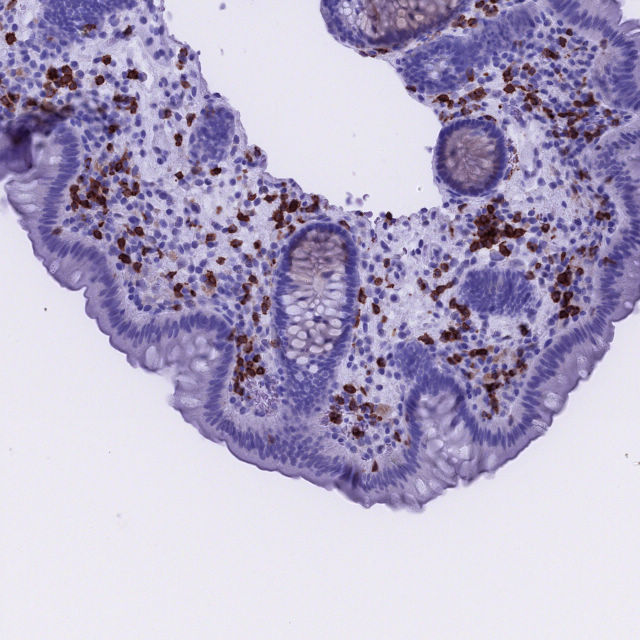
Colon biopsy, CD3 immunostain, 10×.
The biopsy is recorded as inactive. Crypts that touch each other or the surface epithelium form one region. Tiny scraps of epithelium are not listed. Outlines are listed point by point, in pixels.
Epithelium makes up about 40% of the tissue, in 7 regions, 3 cut by the border.
Epithelium:
639,20 627,18 617,0 546,0 560,19 601,45 593,79 606,100 638,115 593,158 623,220 599,264 589,315 544,352 512,413 500,420 475,415 460,383 424,346 402,345 396,361 413,383 405,404 407,436 396,452 372,464 350,456 316,424 358,321 359,250 341,226 309,224 283,251 272,333 287,399 276,418 260,421 239,416 228,404 236,334 223,319 200,311 140,315 106,256 66,230 63,206 81,147 59,114 27,113 13,128 0,127 0,182 49,274 82,292 87,313 113,347 149,373 170,377 174,406 201,435 242,461 336,490 359,505 419,510 446,490 496,472 542,437 609,350 615,325 639,302
40,39 54,49 68,48 107,14 132,7 136,0 42,0
223,105 207,109 195,120 186,146 186,154 189,158 205,164 214,164 225,155 231,143 237,119 234,113
320,15 330,32 351,46 391,47 460,19 473,0 322,0
541,13 532,6 504,13 467,37 442,38 423,45 406,61 403,76 408,86 426,94 450,93 471,80 476,66 533,33
467,118 453,122 439,134 435,170 453,192 478,197 491,192 503,179 508,147 492,120
467,276 462,294 476,312 524,325 538,320 542,300 527,272 514,267 485,268